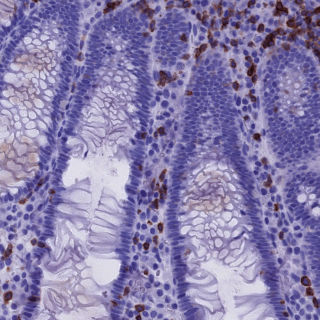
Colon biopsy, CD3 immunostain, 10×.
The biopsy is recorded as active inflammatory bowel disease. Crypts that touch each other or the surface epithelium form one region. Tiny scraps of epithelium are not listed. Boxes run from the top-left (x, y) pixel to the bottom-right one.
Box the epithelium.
(0, 0) to (193, 319)
(165, 49) to (290, 319)
(261, 44) to (319, 294)
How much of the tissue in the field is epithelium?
About 70%.